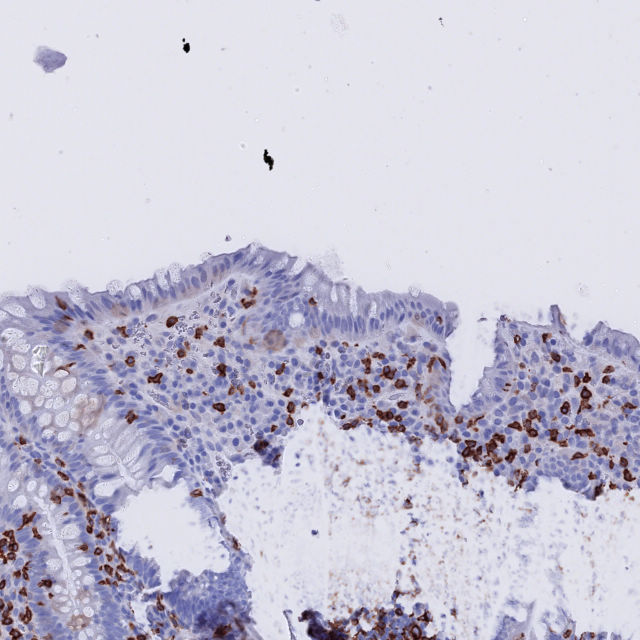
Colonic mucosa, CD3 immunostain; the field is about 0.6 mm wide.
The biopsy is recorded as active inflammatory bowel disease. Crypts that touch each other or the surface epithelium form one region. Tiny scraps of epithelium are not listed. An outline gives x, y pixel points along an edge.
Epithelium:
(459, 306) (415, 288) (352, 288) (310, 261) (298, 265) (298, 256) (254, 243) (158, 270) (123, 287) (35, 288) (3, 298) (0, 529) (21, 548) (25, 593) (40, 638) (132, 639) (87, 509) (70, 485) (20, 449) (7, 424) (48, 448) (76, 477) (106, 521) (118, 557) (150, 590) (162, 586) (161, 566) (143, 556) (139, 544) (120, 541) (122, 522) (115, 513) (128, 505) (129, 496) (182, 482) (201, 526) (218, 525) (199, 478) (165, 428) (115, 382) (78, 338) (80, 328) (167, 309) (232, 277) (248, 278) (255, 289) (251, 310) (232, 330) (266, 353) (321, 339) (367, 343) (402, 329) (417, 329) (444, 344) (460, 325)
(502, 326) (495, 331) (491, 341) (492, 361) (483, 369) (467, 402) (459, 406) (452, 402) (452, 376) (442, 360) (433, 358) (423, 366) (423, 397) (429, 402) (430, 415) (439, 428) (453, 428) (482, 417) (505, 401) (513, 383) (515, 359)
(586, 331) (580, 343) (582, 348) (608, 363) (622, 366) (639, 378) (639, 339) (635, 335) (613, 328) (604, 321)
(598, 472) (594, 464) (580, 454) (562, 451) (539, 465) (527, 480) (525, 490) (529, 494) (537, 492) (543, 480) (548, 483) (558, 481) (565, 490) (581, 493) (594, 481)
(222, 540) (219, 542) (229, 551) (227, 567) (199, 575) (184, 569) (161, 594) (186, 629) (228, 638) (237, 637) (249, 620) (246, 574) (254, 562) (248, 552)
(492, 639) (539, 639) (531, 624) (530, 617) (528, 616) (521, 621) (516, 616) (507, 614) (502, 618)
Epithelium makes up about 45% of the tissue, in 6 regions, 4 cut by the border.